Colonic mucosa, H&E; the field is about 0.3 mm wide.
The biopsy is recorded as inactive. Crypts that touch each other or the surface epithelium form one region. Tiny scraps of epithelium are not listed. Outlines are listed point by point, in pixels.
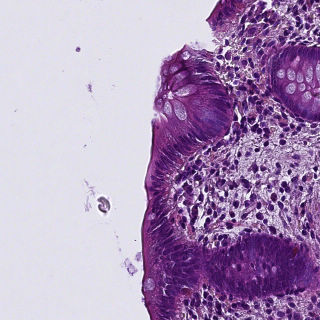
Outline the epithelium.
189,47 164,63 155,100 158,118 153,124 141,227 142,292 150,319 184,319 183,299 203,280 219,292 247,301 312,290 319,284 319,267 310,251 288,239 247,234 231,244 208,247 189,240 177,226 176,173 189,157 227,132 234,111 232,98 207,52
213,33 218,35 230,29 233,22 256,0 219,0 207,20
279,49 268,67 268,82 274,95 295,116 319,123 319,46 290,45
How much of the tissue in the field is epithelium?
About 45%.